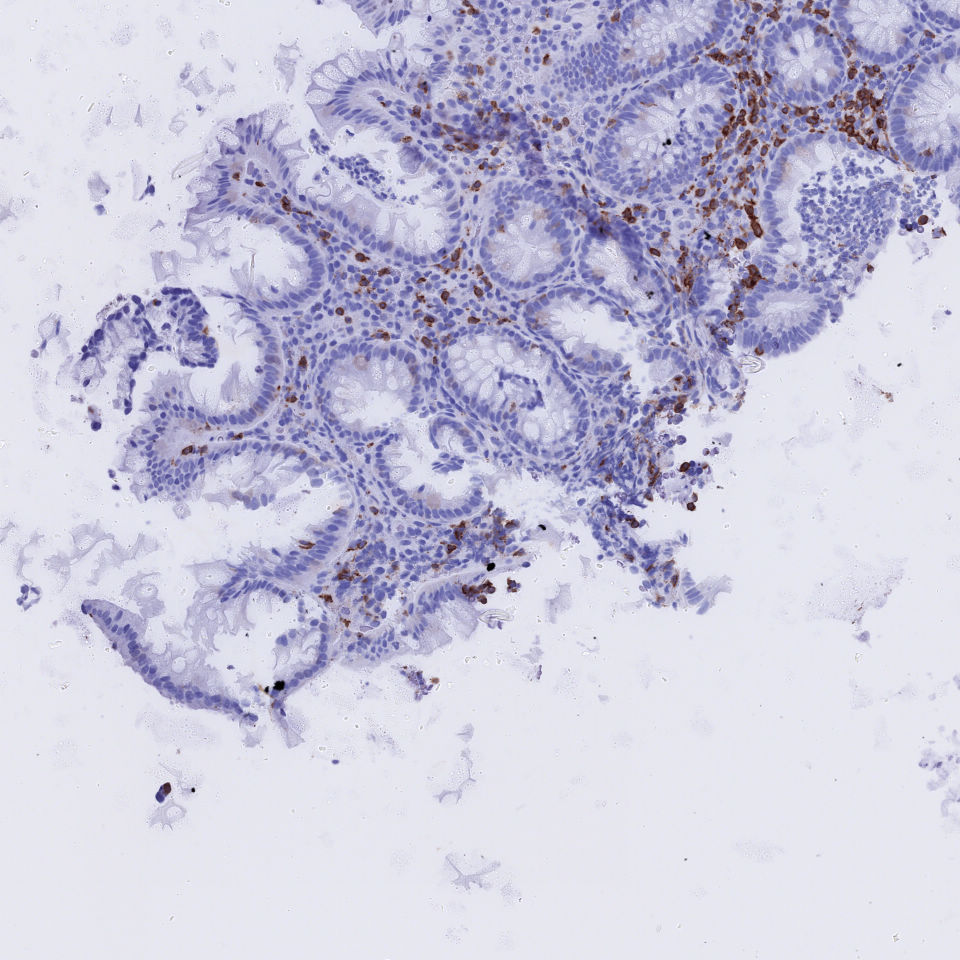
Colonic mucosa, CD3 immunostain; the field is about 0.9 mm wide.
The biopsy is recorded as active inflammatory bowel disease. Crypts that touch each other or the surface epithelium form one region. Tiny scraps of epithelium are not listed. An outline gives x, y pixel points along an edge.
Epithelium:
(460, 0) (341, 0) (375, 38) (389, 30) (388, 43) (374, 50) (341, 52) (307, 77) (307, 105) (328, 139) (343, 134) (349, 140) (373, 130) (376, 141) (396, 147) (402, 185) (431, 178) (420, 194) (394, 195) (384, 171) (365, 154) (340, 156) (321, 139) (314, 145) (321, 166) (303, 183) (301, 169) (310, 155) (301, 139) (284, 137) (289, 122) (270, 108) (224, 125) (215, 137) (216, 146) (207, 151) (208, 161) (196, 178) (194, 202) (185, 212) (184, 240) (197, 254) (216, 263) (232, 256) (231, 222) (245, 221) (257, 230) (273, 232) (296, 250) (287, 255) (295, 280) (256, 277) (252, 258) (229, 269) (232, 290) (217, 288) (211, 293) (232, 305) (235, 325) (245, 323) (241, 335) (257, 350) (251, 378) (243, 378) (236, 364) (215, 399) (208, 399) (205, 390) (198, 397) (191, 386) (194, 370) (214, 369) (220, 358) (210, 313) (187, 286) (165, 285) (161, 291) (168, 316) (177, 326) (177, 359) (183, 369) (160, 372) (150, 382) (138, 409) (143, 416) (120, 443) (117, 467) (129, 477) (129, 489) (138, 502) (153, 498) (171, 502) (180, 520) (191, 514) (187, 502) (200, 498) (226, 509) (240, 502) (246, 510) (268, 506) (279, 512) (301, 498) (298, 493) (278, 498) (279, 490) (305, 475) (312, 488) (321, 487) (325, 479) (336, 484) (339, 503) (286, 547) (252, 543) (235, 560) (194, 563) (193, 574) (207, 573) (209, 579) (199, 583) (182, 626) (163, 626) (168, 634) (190, 640) (189, 646) (167, 641) (159, 650) (147, 638) (149, 621) (165, 613) (158, 587) (147, 582) (147, 573) (133, 581) (137, 612) (103, 598) (86, 598) (79, 610) (126, 666) (163, 698) (190, 710) (222, 714) (243, 728) (255, 727) (266, 709) (277, 727) (290, 734) (295, 724) (288, 698) (323, 676) (335, 658) (345, 669) (366, 673) (406, 655) (428, 657) (452, 642) (449, 625) (463, 636) (473, 634) (495, 593) (493, 582) (482, 572) (428, 584) (407, 619) (373, 632) (352, 633) (337, 647) (337, 630) (330, 618) (300, 612) (298, 625) (274, 641) (272, 652) (282, 667) (273, 682) (261, 684) (250, 673) (236, 681) (237, 693) (206, 662) (217, 651) (217, 634) (235, 636) (253, 627) (248, 614) (252, 602) (290, 604) (296, 587) (330, 565) (344, 545) (357, 507) (350, 480) (301, 447) (261, 440) (189, 444) (195, 436) (249, 427) (269, 413) (284, 373) (282, 342) (272, 317) (299, 310) (325, 286) (326, 264) (318, 247) (285, 219) (244, 196) (245, 165) (258, 161) (299, 204) (332, 221) (373, 254) (418, 268) (445, 260) (469, 228) (465, 199) (449, 170) (373, 97) (378, 90) (389, 90) (428, 109) (436, 105) (455, 60) (452, 41) (467, 25); excluding (407, 205) (415, 205) (417, 202) (420, 202) (425, 208) (434, 207) (438, 211) (437, 215) (439, 221) (433, 233) (432, 239) (435, 241) (433, 245) (431, 245) (427, 239) (417, 239) (416, 231) (420, 226) (420, 221) (418, 219) (408, 220)
(732, 2) (632, 3) (599, 32) (565, 46) (543, 75) (541, 92) (554, 101) (575, 101) (673, 69) (722, 39)
(730, 74) (698, 65) (629, 99) (595, 150) (603, 186) (622, 197) (655, 199) (686, 185) (730, 127) (738, 105)
(789, 18) (767, 35) (762, 45) (762, 66) (768, 81) (789, 101) (815, 103) (828, 98) (843, 82) (845, 60) (828, 30) (817, 21)
(832, 8) (850, 49) (879, 67) (895, 65) (914, 50) (925, 18) (959, 30) (959, 5) (947, 0) (835, 0)
(959, 41) (924, 58) (900, 89) (890, 111) (890, 131) (899, 156) (920, 172) (959, 169) (959, 113) (941, 120) (931, 111) (935, 90) (943, 92) (945, 101) (959, 95) (959, 87) (948, 73) (950, 67) (959, 67)
(620, 217) (586, 228) (577, 257) (585, 287) (557, 287) (527, 303) (522, 318) (538, 342) (488, 322) (461, 326) (441, 341) (440, 367) (454, 397) (532, 458) (559, 460) (587, 436) (590, 404) (567, 365) (590, 377) (625, 367) (620, 350) (568, 331) (557, 312) (602, 306) (613, 323) (660, 318) (671, 303) (666, 279)
(544, 178) (499, 180) (482, 197) (486, 224) (478, 257) (490, 279) (513, 293) (553, 281) (574, 258) (569, 198)
(842, 133) (811, 132) (779, 151) (760, 196) (763, 233) (749, 269) (750, 291) (739, 309) (728, 313) (719, 302) (733, 262) (718, 250) (705, 250) (696, 261) (690, 291) (699, 306) (694, 323) (707, 340) (706, 386) (715, 397) (731, 401) (746, 384) (735, 351) (767, 360) (796, 353) (826, 328) (827, 320) (836, 322) (844, 313) (841, 292) (808, 267) (789, 213) (798, 164) (819, 165) (817, 147) (826, 146) (836, 157) (861, 153) (861, 146)
(138, 294) (131, 296) (96, 328) (82, 347) (72, 370) (73, 380) (89, 391) (98, 388) (106, 378) (108, 370) (105, 365) (120, 357) (122, 363) (112, 407) (125, 415) (131, 413) (134, 407) (135, 375) (141, 372) (161, 344) (161, 338) (149, 318) (146, 302)
(332, 350) (319, 365) (315, 377) (314, 395) (319, 412) (347, 446) (377, 444) (375, 468) (397, 503) (406, 512) (424, 521) (450, 522) (477, 511) (485, 502) (485, 496) (494, 491) (497, 482) (492, 476) (475, 471) (465, 493) (451, 499) (444, 498) (425, 482) (406, 487) (402, 481) (411, 470) (399, 464) (398, 460) (404, 441) (409, 450) (416, 450) (408, 429) (398, 419) (390, 424) (366, 426) (362, 420) (349, 417) (353, 413) (353, 390) (356, 386) (365, 392) (376, 391) (395, 396) (408, 414) (417, 413) (423, 401) (423, 370) (418, 358) (396, 344) (382, 345) (357, 339)
(642, 356) (644, 364) (649, 366) (648, 374) (655, 382) (667, 382) (674, 390) (688, 396) (701, 395) (699, 370) (690, 357) (674, 346) (654, 346)
(429, 425) (428, 440) (438, 451) (437, 459) (430, 466) (435, 475) (447, 476) (450, 472) (461, 471) (465, 465) (474, 467) (486, 458) (471, 432) (459, 421) (439, 417)
(677, 584) (679, 594) (686, 606) (696, 606) (698, 615) (705, 614) (715, 605) (716, 597) (720, 591) (731, 591) (730, 580) (727, 577) (707, 578) (697, 583) (686, 567) (681, 572)
Epithelium makes up about 55% of the tissue, in 14 regions, 4 cut by the border.